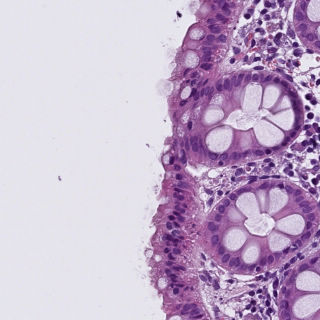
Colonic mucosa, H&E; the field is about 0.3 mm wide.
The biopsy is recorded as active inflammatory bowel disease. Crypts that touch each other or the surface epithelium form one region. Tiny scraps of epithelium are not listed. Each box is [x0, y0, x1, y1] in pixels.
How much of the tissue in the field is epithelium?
About 60%.
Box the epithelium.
[148, 0, 319, 319]
[293, 0, 319, 52]
[278, 251, 319, 319]